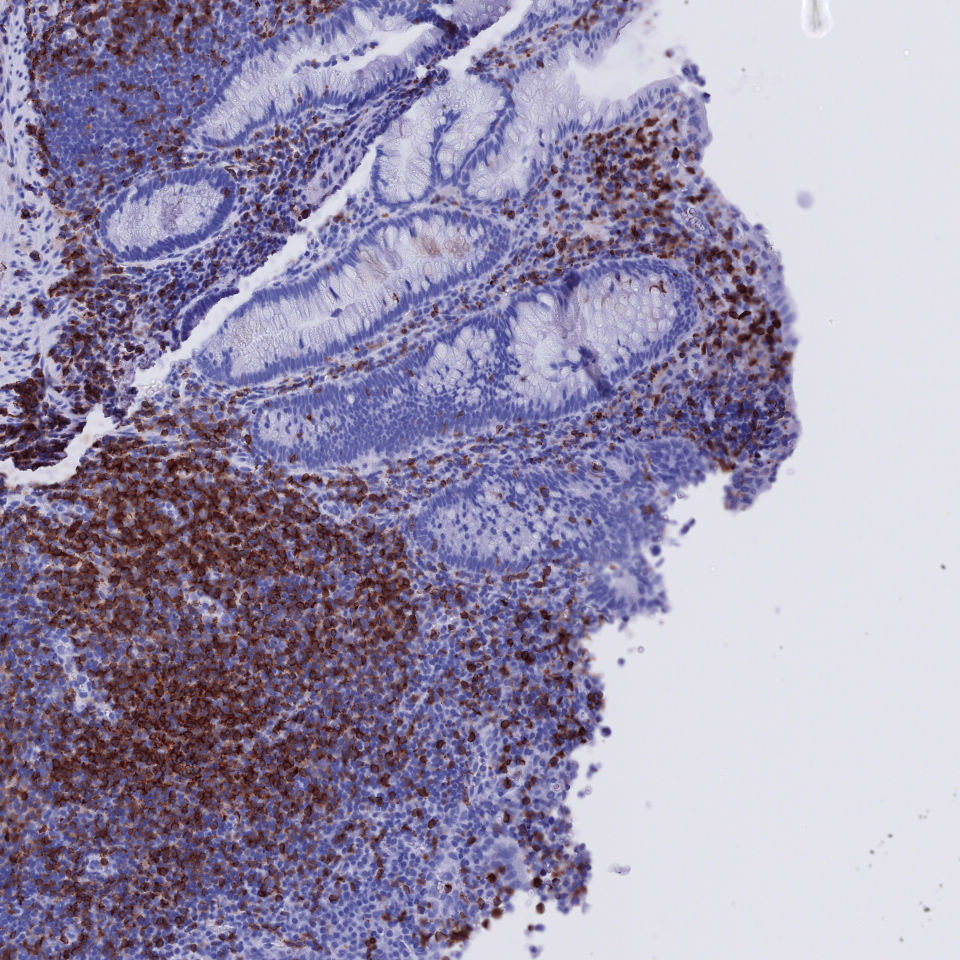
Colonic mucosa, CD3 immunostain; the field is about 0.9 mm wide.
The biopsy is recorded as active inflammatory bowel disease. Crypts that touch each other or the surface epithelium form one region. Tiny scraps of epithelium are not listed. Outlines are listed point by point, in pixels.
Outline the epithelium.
517,0 351,0 322,22 300,20 236,44 222,82 194,113 195,136 233,148 310,109 360,109 455,55; excluding 426,26 419,38 399,54 377,57 346,76 333,70 314,74 309,68 298,66 290,79 282,78 292,61 305,51 330,54 352,48 376,33 404,33 414,27
705,93 674,74 625,100 597,105 575,81 560,85 558,75 571,61 595,67 631,19 615,15 561,34 502,75 468,66 458,81 443,68 374,143 370,188 391,210 418,205 441,187 473,205 500,208 531,195 566,141 634,123 677,94 686,100 684,138 702,163 713,140
510,36 516,39 546,26 572,20 584,14 599,0 530,0
236,185 221,169 166,173 123,192 99,217 98,233 125,262 149,262 188,249 226,222
511,233 489,218 437,208 381,221 310,276 258,290 194,351 195,363 231,387 322,367 413,307 492,270
753,224 750,230 759,244 764,263 763,283 777,315 782,321 780,329 782,342 788,351 796,353 802,337 795,328 798,312 791,290 786,284 786,267 782,261 782,252 774,247 774,243 769,237 769,231 764,224
703,299 683,272 655,260 573,272 360,381 263,403 247,438 279,463 322,470 577,413 670,351 698,322
699,448 670,436 486,467 409,514 402,529 433,560 481,574 622,563 634,592 605,578 592,599 624,618 651,615 668,595 660,570 676,523 668,512 700,477
494,843 489,850 486,861 489,869 513,894 523,893 527,889 526,864 520,848 508,841
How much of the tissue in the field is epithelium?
About 25%.